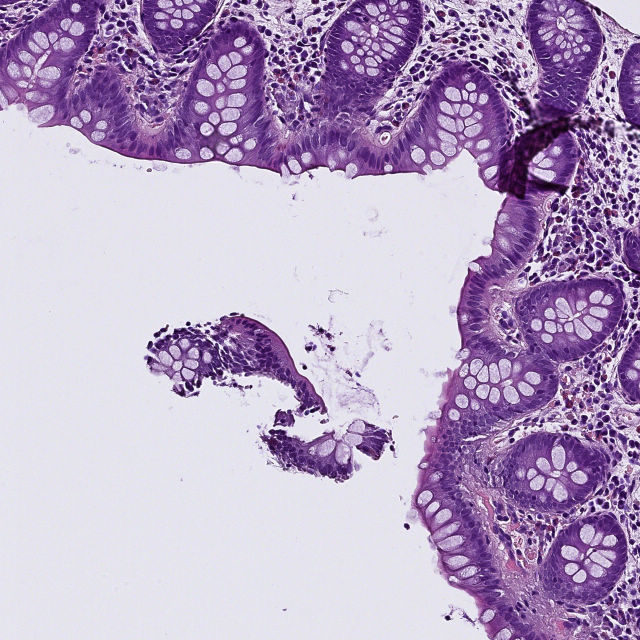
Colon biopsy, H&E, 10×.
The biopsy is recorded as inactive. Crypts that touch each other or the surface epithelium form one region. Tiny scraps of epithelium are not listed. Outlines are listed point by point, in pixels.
Epithelium makes up about 60% of the tissue, in 11 regions, 7 cut by the border.
Epithelium:
(3, 46) (0, 111) (16, 105) (44, 112) (48, 127) (70, 127) (93, 144) (131, 159) (181, 165) (221, 162) (281, 177) (319, 168) (375, 177) (440, 170) (463, 150) (469, 153) (485, 186) (504, 199) (490, 253) (470, 264) (460, 291) (460, 366) (444, 388) (440, 415) (426, 432) (412, 503) (448, 582) (475, 600) (478, 620) (491, 639) (564, 639) (516, 611) (497, 552) (462, 481) (476, 438) (549, 402) (559, 386) (559, 367) (601, 344) (624, 310) (623, 292) (613, 281) (590, 277) (546, 282) (520, 296) (515, 314) (523, 348) (506, 344) (492, 322) (496, 297) (531, 256) (547, 199) (562, 192) (574, 173) (579, 152) (568, 130) (549, 124) (513, 146) (500, 94) (486, 75) (459, 61) (442, 70) (418, 110) (386, 142) (348, 124) (285, 137) (265, 102) (266, 47) (245, 22) (230, 23) (210, 41) (173, 118) (149, 128) (138, 119) (111, 67) (100, 67) (85, 85) (72, 89) (78, 61) (96, 33) (106, 0) (61, 0)
(141, 21) (151, 42) (167, 54) (198, 36) (220, 0) (142, 0)
(419, 0) (358, 0) (337, 19) (317, 89) (327, 112) (354, 117) (372, 112) (419, 40) (424, 22)
(533, 0) (526, 27) (540, 70) (537, 108) (543, 117) (563, 119) (585, 99) (604, 36) (586, 1)
(630, 48) (623, 60) (618, 89) (619, 102) (627, 121) (639, 130) (639, 43)
(639, 223) (638, 227) (626, 238) (624, 245) (624, 260) (631, 271) (639, 277)
(148, 359) (186, 387) (198, 386) (204, 379) (216, 378) (224, 372) (260, 375) (289, 386) (300, 412) (315, 411) (324, 404) (297, 369) (282, 339) (262, 322) (237, 312) (221, 317) (211, 327) (207, 340) (186, 329) (177, 330) (160, 340)
(638, 332) (626, 349) (618, 365) (618, 378) (621, 386) (629, 397) (639, 402) (639, 332)
(261, 436) (261, 440) (278, 458) (284, 470) (297, 468) (339, 483) (350, 479) (353, 472) (360, 469) (354, 459) (354, 449) (375, 459) (381, 456) (389, 441) (385, 430) (363, 418) (353, 420) (341, 438) (330, 432) (311, 441) (304, 441) (297, 436) (290, 436) (285, 430) (295, 423) (290, 410) (279, 410) (275, 415) (274, 427) (267, 435)
(486, 462) (492, 479) (519, 507) (553, 514) (583, 502) (610, 469) (604, 451) (550, 432) (531, 434)
(614, 518) (587, 516) (558, 535) (539, 570) (539, 581) (551, 598) (590, 604) (614, 588) (629, 557) (625, 533)